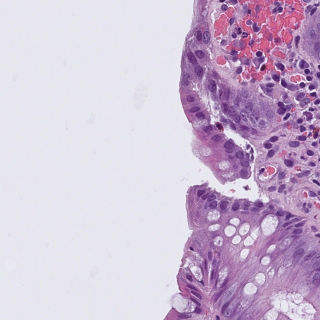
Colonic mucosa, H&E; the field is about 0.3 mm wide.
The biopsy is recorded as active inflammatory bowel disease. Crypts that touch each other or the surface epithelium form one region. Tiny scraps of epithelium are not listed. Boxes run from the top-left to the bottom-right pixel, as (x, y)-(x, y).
Epithelium:
(179, 0)-(276, 184)
(302, 12)-(319, 61)
(164, 184)-(319, 319)
Epithelium makes up about 55% of the tissue, in 3 regions, 3 cut by the border.